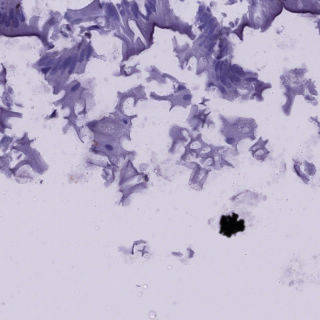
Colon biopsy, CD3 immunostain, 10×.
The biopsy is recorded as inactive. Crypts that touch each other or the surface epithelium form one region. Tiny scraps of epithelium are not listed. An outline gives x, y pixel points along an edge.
Epithelium makes up about 40% of the tissue, in 3 regions, 1 cut by the border.
Epithelium:
(0, 36) (33, 37) (45, 46) (50, 31) (60, 20) (74, 25) (92, 23) (100, 26) (102, 31) (114, 32) (123, 51) (122, 60) (126, 60) (153, 43) (155, 26) (178, 28) (193, 40) (197, 65) (206, 74) (207, 82) (220, 97) (232, 101) (260, 97) (265, 90) (265, 84) (257, 75) (232, 62) (234, 44) (229, 35) (233, 34) (242, 41) (245, 27) (260, 28) (262, 31) (282, 11) (319, 16) (319, 0) (249, 0) (248, 16) (244, 15) (239, 22) (236, 18) (227, 26) (223, 26) (221, 21) (200, 8) (195, 17) (199, 31) (196, 36) (191, 26) (174, 20) (168, 0) (141, 0) (143, 6) (132, 0) (118, 0) (114, 4) (94, 0) (81, 8) (70, 8) (63, 13) (51, 10) (44, 22) (36, 15) (29, 17) (22, 0) (0, 0)
(86, 40) (81, 40) (70, 47) (46, 50) (34, 64) (47, 83) (64, 92) (61, 103) (67, 110) (68, 123) (73, 126) (80, 116) (87, 113) (87, 106) (93, 98) (91, 91) (73, 82) (73, 78) (83, 74) (89, 63) (97, 56) (93, 45)
(186, 86) (175, 79) (172, 82) (173, 90) (168, 94) (148, 92) (142, 84) (121, 93) (117, 98) (113, 112) (109, 116) (88, 123) (92, 134) (89, 149) (91, 153) (115, 164) (125, 161) (123, 167) (127, 169) (129, 165) (125, 161) (131, 154) (123, 147) (122, 141) (131, 130) (136, 117) (134, 109) (137, 104) (152, 99) (166, 101) (173, 107) (187, 107) (191, 102) (191, 96)